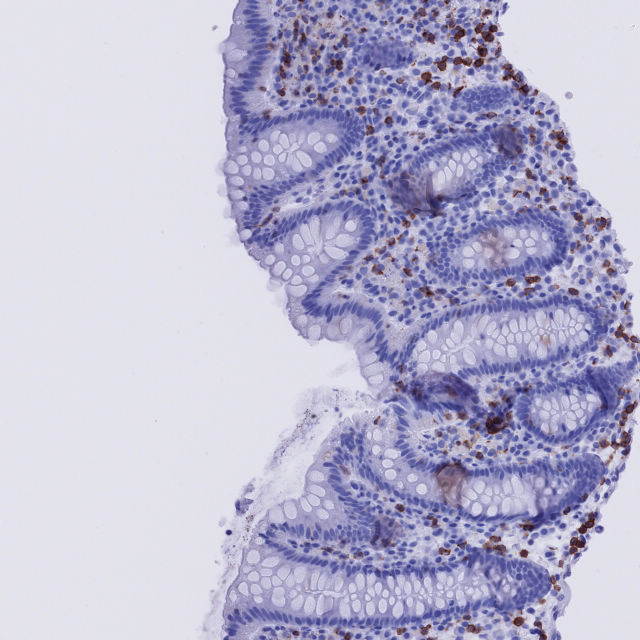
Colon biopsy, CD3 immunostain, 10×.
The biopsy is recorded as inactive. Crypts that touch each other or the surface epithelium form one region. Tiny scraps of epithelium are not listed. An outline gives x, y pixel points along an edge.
Epithelium:
(237, 0) (221, 48) (222, 172) (241, 244) (284, 286) (298, 335) (352, 346) (371, 409) (339, 424) (304, 476) (302, 494) (272, 505) (255, 526) (224, 596) (221, 639) (251, 639) (268, 624) (380, 630) (484, 609) (522, 610) (552, 586) (548, 571) (531, 561) (477, 550) (439, 565) (380, 569) (305, 555) (287, 541) (349, 547) (389, 541) (390, 523) (350, 490) (352, 473) (410, 505) (479, 524) (544, 524) (587, 500) (607, 473) (594, 455) (471, 468) (430, 459) (417, 434) (465, 418) (486, 379) (586, 355) (605, 339) (608, 323) (594, 306) (559, 293) (473, 303) (401, 333) (380, 307) (335, 294) (373, 243) (372, 212) (351, 200) (280, 207) (295, 189) (342, 163) (362, 143) (366, 126) (349, 110) (272, 109) (266, 97) (275, 55) (273, 0)
(361, 62) (367, 68) (399, 69) (406, 67) (414, 60) (413, 52) (399, 41) (379, 41) (369, 44) (363, 50)
(524, 137) (518, 130) (502, 127) (429, 147) (390, 183) (392, 200) (414, 213) (466, 201) (520, 158)
(459, 96) (460, 103) (469, 114) (505, 109) (510, 102) (511, 92) (502, 84) (480, 84) (465, 89)
(569, 225) (547, 210) (519, 209) (447, 238) (428, 268) (449, 286) (543, 275) (563, 262)
(638, 360) (633, 358) (589, 369) (564, 381) (526, 387) (518, 399) (517, 415) (527, 430) (546, 443) (575, 442) (615, 409) (638, 374)
Epithelium makes up about 55% of the tissue, in 6 regions, 2 cut by the border.